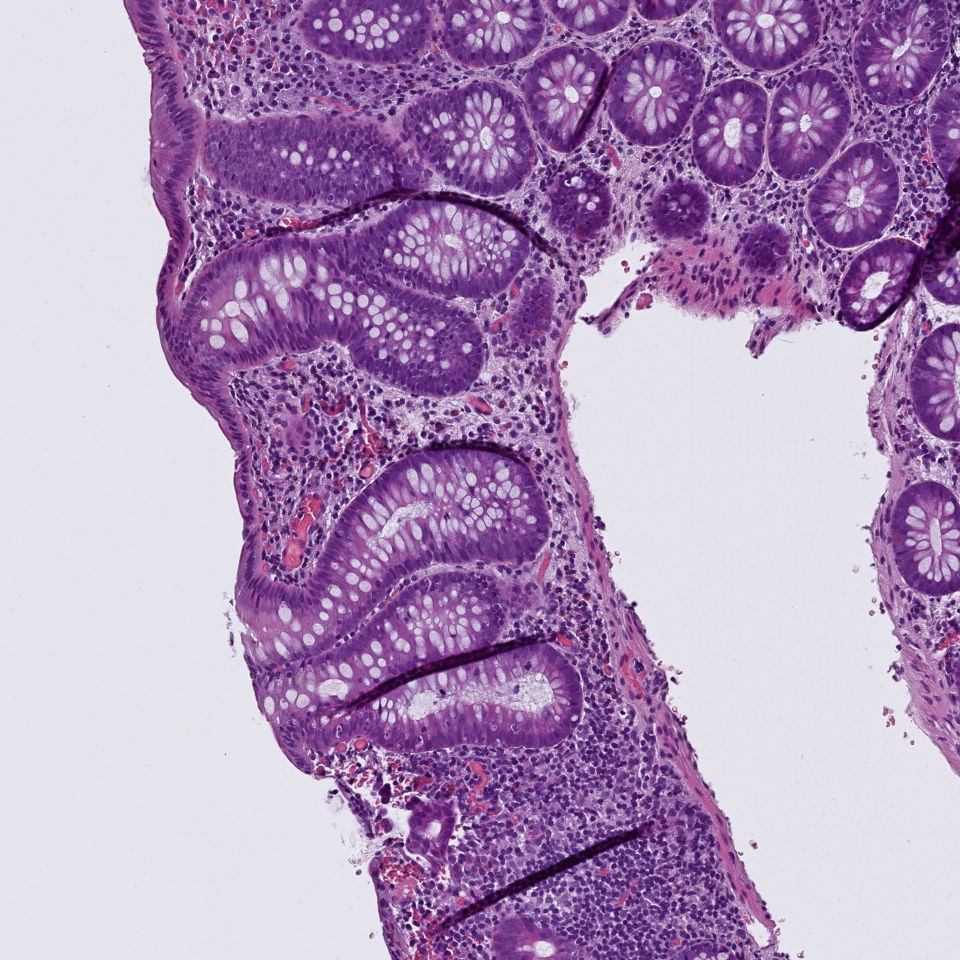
Colon biopsy, H&E, 10×.
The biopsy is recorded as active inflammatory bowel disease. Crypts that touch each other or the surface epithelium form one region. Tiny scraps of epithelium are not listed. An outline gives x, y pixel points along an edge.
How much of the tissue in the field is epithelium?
About 50%.
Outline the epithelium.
(124, 0) (151, 76) (149, 175) (169, 237) (156, 327) (173, 373) (234, 453) (244, 659) (280, 750) (307, 771) (318, 753) (351, 741) (402, 754) (460, 744) (547, 748) (564, 740) (583, 710) (572, 666) (536, 640) (493, 645) (528, 609) (517, 580) (432, 573) (328, 651) (418, 570) (532, 560) (551, 521) (527, 464) (494, 442) (431, 443) (359, 495) (311, 578) (287, 586) (263, 568) (249, 438) (230, 395) (233, 373) (325, 342) (345, 346) (358, 368) (409, 394) (462, 393) (485, 361) (478, 326) (457, 305) (403, 285) (474, 300) (501, 292) (528, 257) (525, 222) (494, 204) (423, 193) (357, 232) (235, 248) (201, 270) (181, 304) (176, 289) (191, 236) (186, 188) (198, 158) (225, 187) (283, 205) (348, 208) (409, 193) (422, 183) (421, 161) (449, 184) (493, 197) (520, 185) (535, 159) (521, 105) (481, 81) (420, 98) (390, 127) (330, 115) (206, 119) (185, 90) (166, 0); excluding (550, 690) (549, 702) (538, 710) (513, 707) (490, 697) (491, 693) (498, 698) (501, 697) (509, 685) (526, 678) (534, 678) (539, 684) (546, 685)
(298, 24) (314, 49) (382, 66) (419, 55) (434, 19) (426, 0) (314, 0)
(442, 19) (445, 49) (457, 62) (478, 68) (528, 56) (545, 28) (539, 0) (451, 0)
(701, 60) (676, 43) (653, 41) (628, 52) (610, 70) (594, 53) (566, 45) (529, 69) (525, 99) (537, 131) (560, 152) (574, 150) (589, 136) (607, 90) (617, 129) (634, 143) (658, 146) (681, 134) (704, 81)
(546, 0) (552, 13) (564, 25) (589, 36) (618, 26) (626, 18) (631, 0)
(643, 16) (661, 21) (682, 15) (699, 0) (637, 0)
(846, 91) (833, 74) (810, 70) (791, 78) (769, 110) (767, 96) (757, 85) (745, 80) (725, 83) (707, 97) (697, 115) (693, 156) (702, 173) (723, 186) (748, 182) (765, 152) (777, 173) (801, 180) (816, 173) (846, 135) (852, 116)
(713, 3) (721, 42) (736, 60) (754, 69) (776, 71) (793, 63) (814, 46) (822, 26) (815, 0)
(959, 87) (940, 95) (930, 112) (933, 154) (947, 182) (949, 206) (924, 247) (887, 239) (851, 264) (838, 295) (843, 318) (857, 331) (876, 328) (902, 309) (920, 283) (938, 301) (959, 306)
(943, 0) (869, 4) (854, 44) (854, 67) (862, 88) (877, 103) (893, 107) (915, 99) (938, 72) (950, 41)
(580, 168) (558, 180) (544, 212) (550, 227) (558, 233) (595, 239) (609, 222) (613, 201) (605, 178) (593, 169)
(688, 181) (679, 181) (666, 187) (658, 194) (649, 210) (650, 220) (656, 232) (670, 241) (686, 241) (698, 236) (710, 213) (708, 197) (698, 186)
(762, 223) (741, 240) (740, 261) (742, 267) (752, 275) (771, 277) (779, 274) (789, 263) (791, 242) (781, 227)
(873, 143) (852, 147) (829, 168) (809, 197) (810, 218) (820, 236) (833, 246) (850, 248) (874, 239) (894, 216) (900, 196) (899, 172) (892, 159)
(546, 279) (540, 279) (524, 292) (508, 318) (514, 339) (526, 346) (537, 344) (551, 324) (555, 291)
(948, 323) (922, 343) (910, 369) (910, 392) (929, 432) (959, 442) (959, 323)
(923, 481) (905, 491) (895, 505) (890, 524) (892, 556) (912, 588) (933, 597) (959, 591) (959, 502) (942, 484)
(376, 855) (369, 863) (368, 873) (374, 886) (377, 911) (382, 923) (385, 944) (391, 959) (411, 959) (407, 934) (396, 922) (393, 915) (395, 893) (383, 883) (379, 876) (383, 868) (395, 866) (398, 859) (395, 856)
(426, 803) (409, 820) (408, 848) (424, 857) (433, 868) (438, 868) (445, 862) (456, 815) (446, 804)
(493, 941) (498, 959) (578, 959) (571, 941) (530, 916) (505, 921)
(672, 959) (737, 959) (728, 948) (716, 942) (696, 944) (683, 950)